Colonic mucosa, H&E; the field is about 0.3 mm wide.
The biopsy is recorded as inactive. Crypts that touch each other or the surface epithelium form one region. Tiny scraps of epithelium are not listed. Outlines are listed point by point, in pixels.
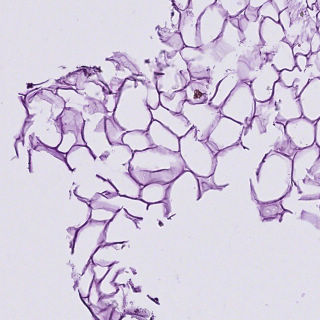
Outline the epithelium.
There is no epithelium in this field.